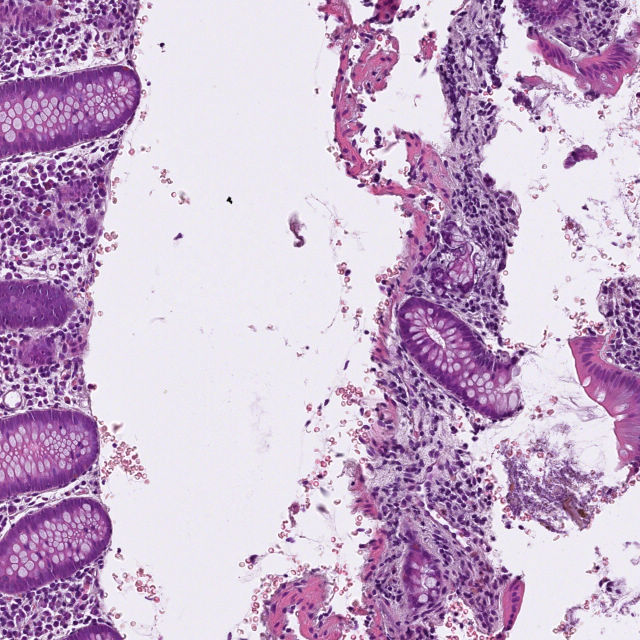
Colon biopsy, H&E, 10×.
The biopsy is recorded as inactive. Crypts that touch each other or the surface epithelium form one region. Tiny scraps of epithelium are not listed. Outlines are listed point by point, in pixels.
Epithelium:
(139, 76) (107, 65) (0, 84) (0, 160) (65, 149) (122, 127) (139, 108)
(0, 0) (0, 25) (15, 32) (27, 32) (50, 26) (57, 16) (53, 8) (41, 4)
(515, 0) (525, 18) (532, 23) (526, 35) (535, 42) (535, 50) (548, 65) (572, 77) (587, 96) (595, 99) (615, 94) (624, 79) (635, 72) (639, 62) (639, 23) (633, 23) (600, 55) (578, 57) (539, 31) (540, 27) (547, 29) (566, 21) (574, 11) (575, 0)
(448, 214) (442, 222) (443, 243) (430, 270) (430, 280) (449, 293) (466, 294) (504, 269) (504, 239) (498, 231) (468, 230)
(0, 282) (0, 330) (56, 327) (64, 323) (75, 308) (73, 300) (62, 289) (48, 282)
(16, 351) (16, 358) (27, 368) (47, 367) (52, 364) (57, 357) (57, 352) (54, 346) (42, 339) (27, 340) (22, 343)
(409, 299) (397, 314) (398, 332) (418, 365) (477, 413) (496, 421) (517, 416) (525, 405) (514, 380) (521, 371) (518, 360) (492, 354) (444, 307) (419, 297)
(598, 322) (581, 330) (570, 342) (581, 386) (614, 419) (620, 466) (635, 474) (639, 469) (639, 377) (606, 361) (605, 327)
(106, 508) (78, 497) (21, 519) (0, 540) (0, 591) (14, 595) (63, 580) (95, 561) (112, 538)
(95, 420) (68, 408) (0, 418) (0, 503) (64, 486) (86, 473) (101, 450)
(62, 639) (124, 639) (117, 630) (104, 624) (82, 627)
(415, 540) (408, 547) (402, 582) (410, 610) (429, 612) (439, 607) (444, 599) (445, 578) (435, 555)
(518, 577) (507, 578) (504, 581) (501, 606) (502, 620) (507, 629) (512, 628) (516, 621) (525, 592) (525, 585)
Epithelium makes up about 25% of the tissue, in 13 regions, 8 cut by the border.